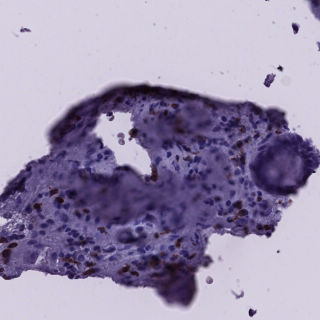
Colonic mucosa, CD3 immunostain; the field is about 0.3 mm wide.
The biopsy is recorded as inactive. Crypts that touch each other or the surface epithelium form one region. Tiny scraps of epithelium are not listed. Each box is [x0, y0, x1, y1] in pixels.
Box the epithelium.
[251, 134, 319, 198]
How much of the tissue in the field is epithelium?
About 5%.